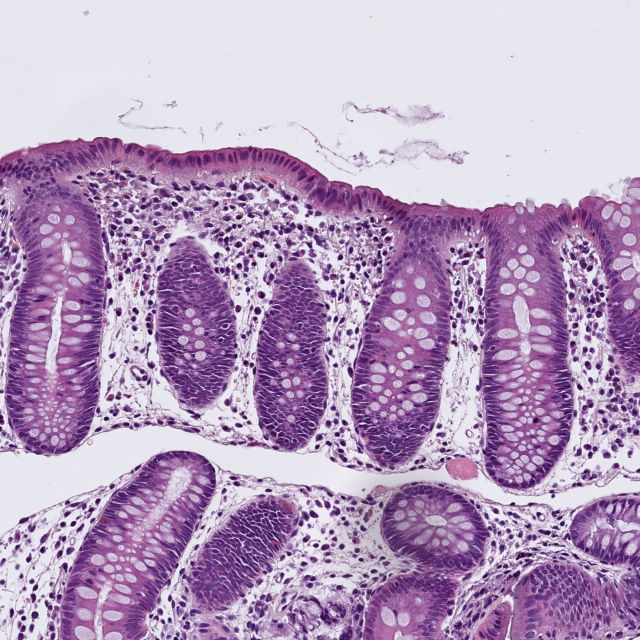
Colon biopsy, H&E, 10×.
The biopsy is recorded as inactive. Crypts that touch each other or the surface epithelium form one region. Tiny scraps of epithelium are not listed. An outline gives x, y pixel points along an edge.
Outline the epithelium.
0,158 0,197 12,197 10,217 26,262 10,323 5,405 14,431 36,453 58,456 78,447 100,400 107,321 102,226 69,179 106,166 182,180 261,174 322,210 379,216 388,225 396,251 364,324 351,386 355,428 383,468 408,463 438,415 450,358 448,253 454,244 485,251 480,391 487,425 483,460 495,483 521,492 534,488 571,439 576,395 562,245 573,236 587,238 600,256 608,333 623,385 639,380 639,177 620,202 589,196 574,207 518,203 480,210 407,203 375,187 331,180 271,147 175,153 97,137; excluding 61,297 62,298 61,309 60,310 60,331 61,334 59,337 58,345 56,349 56,354 54,357 55,369 51,373 46,367 47,364 47,351 49,347 49,342 53,334 53,316 55,313 55,307 58,298
189,235 174,244 158,279 155,341 163,377 183,405 200,410 227,388 238,327 228,289
302,260 278,275 259,332 253,380 262,433 290,453 310,442 330,395 328,315 316,276
207,458 158,454 111,497 72,567 60,639 150,639 147,617 217,491
290,503 275,496 260,496 240,507 204,544 189,580 192,599 198,607 212,613 224,610 272,570 298,520
462,494 413,483 390,499 381,519 382,536 391,550 424,571 397,576 376,591 363,639 450,639 444,622 460,577 483,559 490,534 481,514
639,497 625,493 601,498 580,511 569,528 577,549 628,569 618,583 568,562 545,562 518,583 513,602 498,605 472,639 545,639 546,631 586,637 619,619 639,619
347,595 330,587 302,595 280,615 272,639 351,639 352,614
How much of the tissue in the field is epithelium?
About 55%.